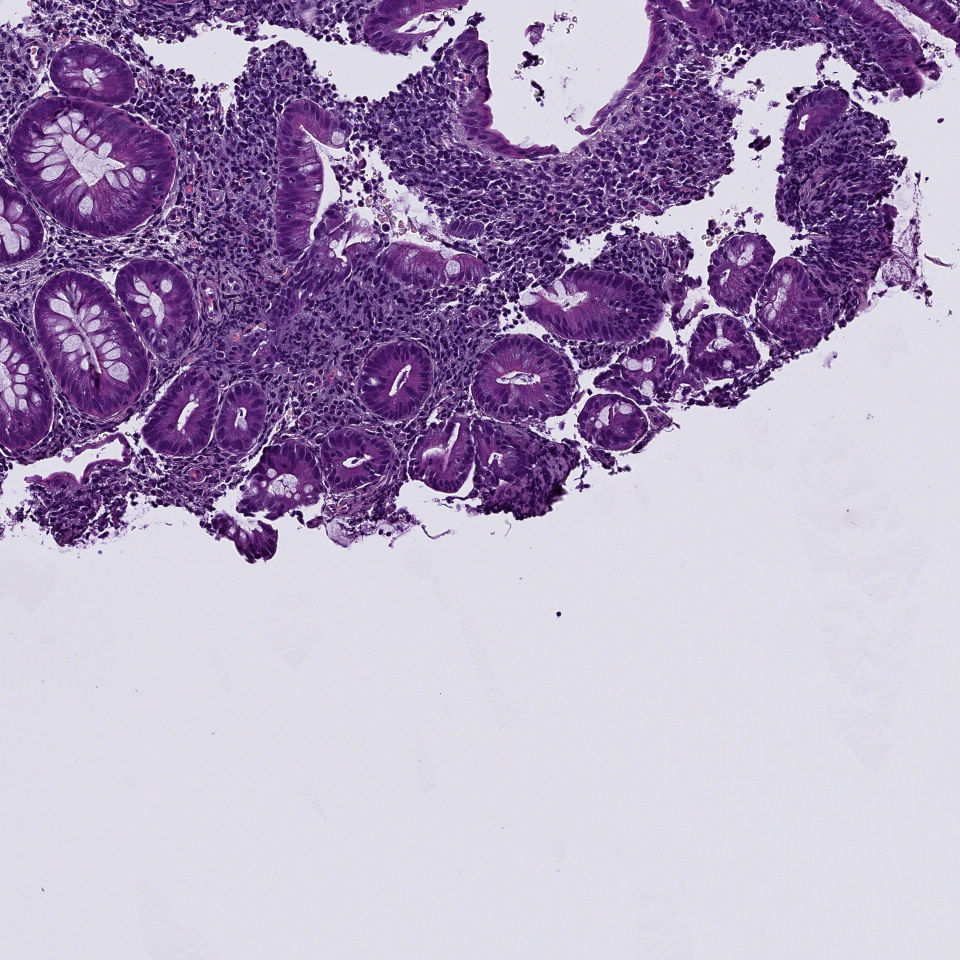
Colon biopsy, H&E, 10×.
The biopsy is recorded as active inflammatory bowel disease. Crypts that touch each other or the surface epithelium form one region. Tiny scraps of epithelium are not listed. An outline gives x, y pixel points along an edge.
Epithelium:
83,43 61,50 50,68 54,84 75,99 39,102 17,126 9,154 27,189 62,224 115,237 159,210 176,157 164,135 110,108 132,96 133,76 107,49; excluding 63,139 71,138 96,155 99,155 104,149 106,151 105,157 115,162 116,167 108,170 97,182 90,184 72,163 65,151
285,111 277,139 279,188 275,216 278,250 291,274 268,312 273,328 281,329 307,301 339,286 370,263 378,264 407,285 426,289 475,285 490,274 487,262 472,255 447,256 410,242 388,245 375,237 368,219 341,203 331,205 317,223 325,169 316,143 346,147 353,128 308,100 296,102
364,36 380,52 407,53 414,47 423,46 429,36 436,34 433,29 412,33 406,28 410,22 421,15 462,6 469,0 384,0 367,20
467,29 455,45 464,64 477,72 477,78 470,88 471,96 460,112 460,127 465,136 482,149 509,158 534,161 540,157 558,155 559,150 554,145 526,147 513,144 492,126 494,118 488,103 492,93 488,77 490,55 474,28
708,0 647,0 644,9 650,22 650,38 642,62 627,78 624,86 615,91 611,99 595,114 588,127 584,128 581,125 575,127 579,134 590,136 596,132 645,81 654,66 662,59 666,50 663,35 665,12 707,35 719,28 720,21
844,92 827,89 804,96 793,107 788,118 784,143 792,149 797,149 819,139 844,113 848,105
824,0 865,31 877,61 896,85 909,92 920,88 919,44 891,12 876,0
892,0 959,46 959,16 943,0
0,179 0,266 10,267 42,249 44,229 26,199
448,226 449,232 464,239 472,239 478,236 482,229 482,226 478,222 469,222 463,219 458,219
712,253 708,285 719,306 742,313 755,302 762,324 800,348 821,338 823,292 801,264 775,262 772,245 757,233 728,239
0,318 0,442 17,449 44,436 54,404 37,354 17,329
61,273 38,294 37,336 58,384 76,406 90,415 109,417 143,390 149,376 147,354 100,281 73,271
133,261 118,274 116,292 148,345 157,353 179,356 199,325 190,284 164,261
142,429 144,439 152,448 172,456 196,453 206,445 212,432 221,447 243,452 263,429 266,398 259,387 244,382 227,394 218,412 219,393 206,374 189,371 170,386
406,339 382,347 366,363 358,380 364,403 389,421 413,415 430,394 434,379 425,351
481,357 472,394 491,416 506,421 553,418 572,405 575,386 569,365 539,339 510,335
523,307 527,317 553,333 612,343 648,335 664,315 660,299 640,281 589,268 556,274
755,343 739,320 713,314 701,320 689,340 686,369 682,360 674,363 672,347 661,338 632,347 594,379 596,387 611,393 594,396 577,419 581,436 611,450 628,447 645,424 639,407 651,402 645,390 674,393 681,383 698,390 708,378 716,382 732,378 757,364
699,277 694,280 691,277 684,275 680,282 674,280 670,284 667,296 669,300 674,303 674,305 671,309 671,317 669,319 674,323 673,328 675,330 683,329 685,325 695,317 699,311 708,307 708,305 702,299 700,302 695,304 692,310 689,309 684,316 682,316 680,313 684,305 683,300 686,297 688,288 693,288 701,284
393,452 384,439 357,429 332,433 321,448 320,463 308,446 297,441 268,447 252,470 250,484 236,510 247,517 266,512 269,519 275,520 290,510 317,503 325,491 324,477 338,493 378,480 388,471
410,454 414,477 432,489 448,494 464,485 474,465 493,481 522,479 532,463 528,447 521,438 486,422 455,418 445,426 428,431
211,521 211,527 219,529 247,559 270,559 276,552 278,533 263,521 258,521 252,529 244,528 229,514 220,513
Epithelium makes up about 35% of the tissue, in 23 regions, 6 cut by the border.